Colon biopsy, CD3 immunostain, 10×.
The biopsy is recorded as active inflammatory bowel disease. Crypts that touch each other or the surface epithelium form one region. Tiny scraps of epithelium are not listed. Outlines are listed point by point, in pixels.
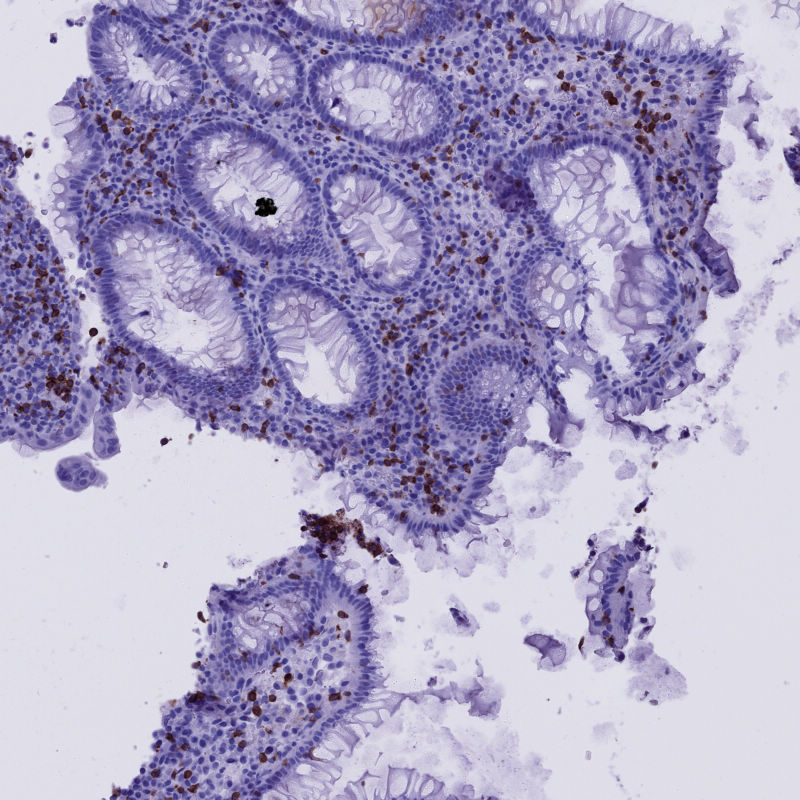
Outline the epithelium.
(63, 99) (53, 112) (54, 126) (63, 130) (67, 155) (50, 176) (48, 210) (57, 234) (77, 243) (84, 237) (86, 190) (103, 162) (101, 133) (85, 104)
(102, 0) (93, 9) (87, 51) (111, 102) (144, 122) (186, 116) (202, 99) (201, 70) (149, 27) (183, 20) (192, 0)
(178, 149) (188, 203) (250, 255) (347, 272) (380, 294) (407, 291) (425, 275) (434, 246) (427, 206) (388, 175) (347, 163) (320, 187) (290, 148) (232, 121) (198, 128)
(209, 44) (220, 80) (234, 98) (259, 111) (288, 111) (308, 88) (315, 112) (333, 132) (399, 156) (431, 150) (449, 133) (451, 97) (435, 76) (411, 64) (344, 52) (323, 57) (307, 72) (288, 43) (247, 23) (218, 31)
(269, 0) (299, 30) (345, 44) (427, 45) (464, 24) (463, 0)
(508, 0) (523, 24) (554, 42) (624, 51) (666, 67) (691, 69) (701, 76) (701, 95) (689, 130) (693, 154) (702, 168) (705, 200) (691, 249) (719, 292) (735, 293) (739, 285) (734, 264) (716, 234) (722, 222) (714, 211) (721, 198) (723, 173) (735, 155) (719, 134) (732, 107) (754, 103) (756, 99) (749, 85) (742, 93) (733, 92) (736, 79) (747, 68) (741, 54) (733, 53) (727, 45) (730, 36) (705, 43) (686, 25) (676, 25) (622, 2) (608, 3) (593, 13) (580, 13) (579, 6) (587, 0)
(101, 226) (91, 247) (95, 284) (118, 338) (184, 403) (255, 393) (263, 349) (239, 278) (170, 221) (127, 212); excluding (167, 307) (175, 306) (207, 322) (213, 328) (208, 344) (187, 358) (180, 357) (182, 351) (179, 348) (167, 350) (156, 341) (157, 328) (166, 324)
(610, 135) (528, 146) (495, 179) (498, 207) (533, 221) (539, 233) (508, 285) (510, 308) (530, 341) (479, 342) (455, 354) (433, 384) (432, 409) (445, 437) (478, 449) (456, 511) (443, 519) (423, 517) (354, 478) (334, 484) (341, 511) (419, 552) (444, 556) (451, 543) (477, 539) (501, 520) (488, 509) (497, 471) (512, 451) (529, 446) (532, 409) (545, 410) (549, 437) (561, 448) (584, 429) (561, 388) (576, 373) (588, 379) (585, 396) (610, 429) (642, 443) (656, 439) (642, 417) (702, 381) (698, 360) (708, 344) (697, 338) (648, 380) (617, 386) (604, 371) (591, 320) (594, 300) (633, 369) (658, 357) (679, 314) (677, 275) (660, 241) (649, 168); excluding (591, 239) (595, 239) (598, 248) (612, 259) (613, 271) (611, 275) (614, 281) (608, 293) (595, 285) (595, 283) (599, 281) (604, 274) (595, 268) (593, 261) (586, 261) (586, 258) (590, 252) (587, 244); excluding (617, 157) (623, 161) (627, 169) (627, 178) (620, 189) (622, 195) (628, 204) (625, 208) (620, 207) (618, 205) (609, 205) (607, 200) (608, 195) (614, 190) (617, 185) (617, 181) (615, 179) (617, 166) (615, 159)
(157, 387) (143, 370) (136, 366) (127, 366) (122, 370) (119, 386) (107, 404) (101, 403) (100, 393) (94, 385) (83, 382) (79, 387) (76, 411) (67, 424) (48, 432) (2, 429) (0, 444) (10, 442) (16, 450) (26, 454) (50, 452) (77, 440) (91, 425) (92, 450) (99, 460) (110, 459) (120, 450) (115, 414) (126, 407) (133, 395) (149, 399) (156, 394)
(273, 279) (261, 291) (259, 314) (269, 356) (288, 393) (305, 410) (338, 424) (373, 417) (383, 393) (382, 359) (355, 316) (313, 283) (293, 276); excluding (309, 346) (323, 351) (325, 359) (331, 364) (330, 371) (335, 378) (335, 384) (340, 393) (346, 397) (343, 401) (325, 402) (316, 394) (307, 396) (300, 390) (299, 385) (305, 381) (310, 370) (310, 364) (305, 358)
(57, 466) (58, 479) (71, 491) (84, 491) (90, 487) (102, 486) (107, 480) (106, 474) (85, 456) (68, 456)
(220, 595) (211, 671) (202, 690) (208, 696) (226, 692) (305, 644) (326, 614) (339, 612) (352, 629) (351, 681) (342, 704) (250, 799) (503, 799) (469, 784) (448, 788) (433, 775) (396, 765) (365, 772) (334, 794) (343, 762) (405, 705) (417, 706) (426, 698) (424, 693) (401, 693) (388, 686) (391, 675) (385, 670) (385, 655) (393, 636) (384, 626) (381, 603) (359, 562) (306, 545) (294, 554) (294, 571) (269, 587) (228, 587)
(641, 531) (608, 546) (579, 586) (588, 632) (594, 643) (602, 642) (610, 646) (616, 642) (614, 620) (629, 571) (639, 562) (646, 546)
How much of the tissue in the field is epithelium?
About 50%.